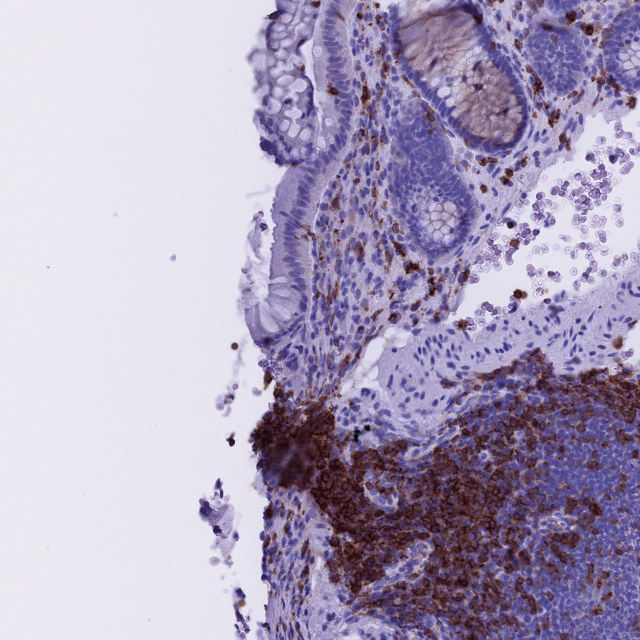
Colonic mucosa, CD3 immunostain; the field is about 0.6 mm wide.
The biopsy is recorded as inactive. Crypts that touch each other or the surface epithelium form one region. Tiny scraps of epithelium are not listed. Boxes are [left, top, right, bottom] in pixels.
Epithelium:
[244, 0, 356, 352]
[386, 0, 530, 154]
[388, 105, 480, 261]
[529, 21, 586, 95]
[603, 5, 639, 92]
Epithelium makes up about 20% of the tissue, in 5 regions, 3 cut by the border.